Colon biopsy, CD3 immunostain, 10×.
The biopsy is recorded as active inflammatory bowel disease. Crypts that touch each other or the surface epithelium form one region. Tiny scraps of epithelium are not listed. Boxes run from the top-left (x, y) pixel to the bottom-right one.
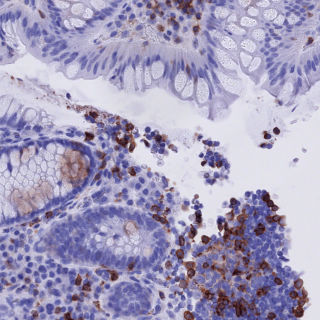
Epithelium makes up about 45% of the tissue, in 4 regions, 2 cut by the border.
Epithelium:
(0, 93) to (97, 229)
(0, 0) to (319, 117)
(39, 206) to (173, 272)
(104, 281) to (152, 317)